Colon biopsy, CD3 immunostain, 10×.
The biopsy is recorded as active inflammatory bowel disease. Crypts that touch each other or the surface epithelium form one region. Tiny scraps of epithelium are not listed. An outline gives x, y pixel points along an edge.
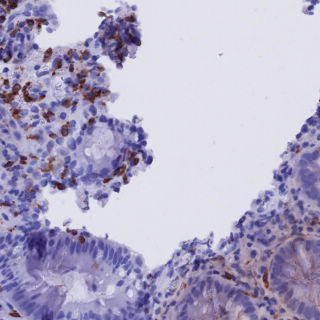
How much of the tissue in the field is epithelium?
About 35%.
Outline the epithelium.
140,130 112,117 92,118 67,147 65,163 86,184 115,176 144,147
0,232 0,296 27,318 142,319 151,281 125,245 50,228
299,235 278,250 265,275 270,289 301,319 319,319 319,239
319,147 304,154 297,165 297,179 305,196 318,208
176,309 176,319 258,319 258,310 244,291 213,276 194,278